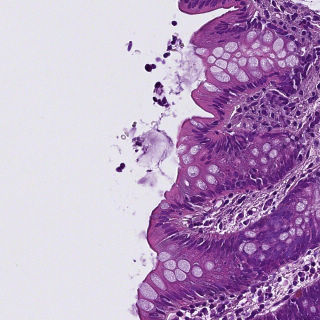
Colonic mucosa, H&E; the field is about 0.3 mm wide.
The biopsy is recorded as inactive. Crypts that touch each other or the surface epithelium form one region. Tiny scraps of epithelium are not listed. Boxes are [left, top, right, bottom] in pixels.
Epithelium:
[136, 0, 319, 319]
[252, 280, 319, 319]
Epithelium makes up about 60% of the tissue, in 2 regions, 2 cut by the border.